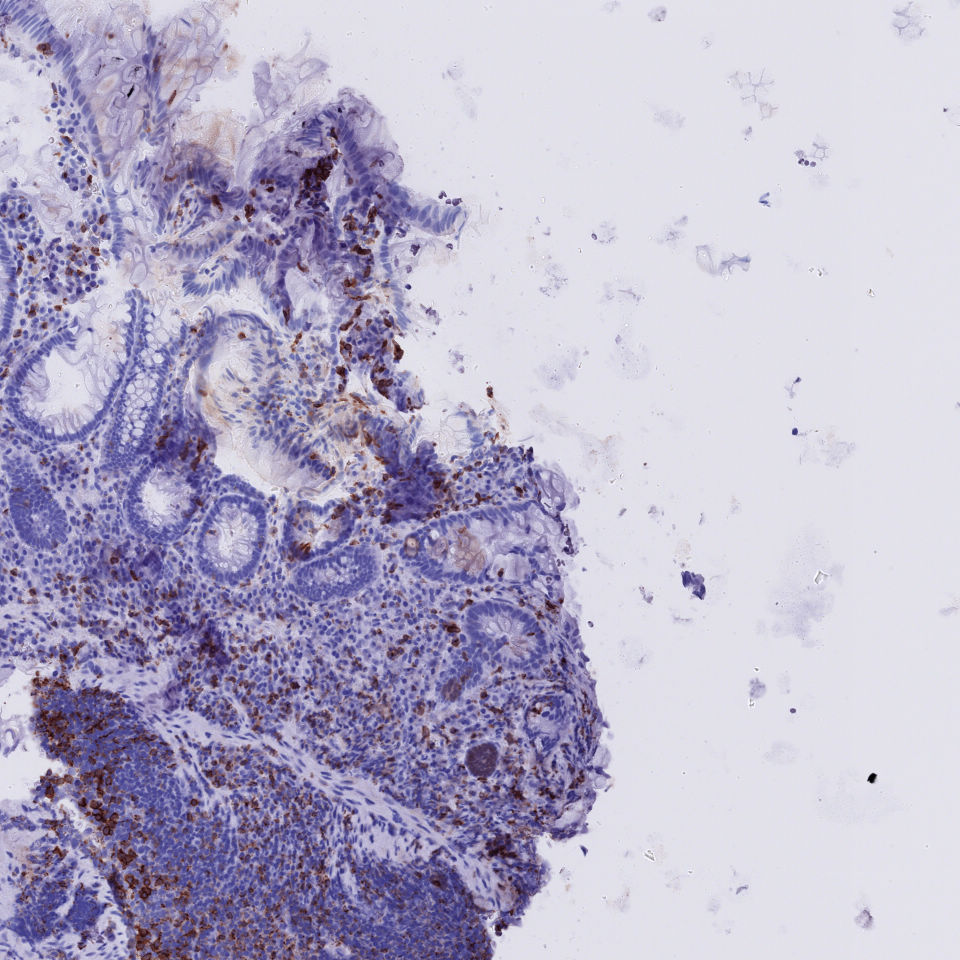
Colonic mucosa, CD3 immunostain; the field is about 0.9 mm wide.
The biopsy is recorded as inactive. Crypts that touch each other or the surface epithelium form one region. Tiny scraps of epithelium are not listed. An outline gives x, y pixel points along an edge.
Epithelium makes up about 35% of the tissue, in 8 regions, 2 cut by the border.
Epithelium:
0,0 0,28 57,72 80,112 103,183 110,252 130,285 116,304 129,318 111,320 105,335 95,325 98,301 80,296 80,311 13,372 4,391 8,413 54,445 85,441 111,415 99,466 112,478 135,470 124,504 130,528 149,541 174,541 202,503 204,469 175,440 152,449 170,376 192,342 173,423 212,447 213,427 236,438 246,460 264,460 273,481 293,495 281,541 301,600 328,605 366,592 382,573 378,552 349,544 356,520 345,501 317,502 341,479 331,454 359,441 388,477 389,523 416,520 444,499 452,465 466,469 483,457 478,415 461,402 442,420 456,450 448,461 435,440 369,409 310,437 262,405 268,323 208,300 251,290 288,332 326,330 335,339 362,299 367,274 340,246 342,213 349,203 374,201 383,222 378,264 406,322 407,234 455,234 469,210 401,183 404,164 387,146 382,118 350,90 301,108 259,145 230,115 196,113 222,54 218,30 204,18 154,21 122,0 60,23 47,0; excluding 53,353 71,367 79,367 82,377 87,381 88,401 82,403 79,410 66,408 58,413 47,414 41,407 48,401 51,391 46,361; excluding 240,252 238,258 225,263 212,278 206,278 198,272 198,267 227,244 230,244; excluding 340,147 351,190 337,200 331,216 301,211 293,219 288,239 279,251 263,238 245,232 243,219 255,210 263,191 293,187 304,162 312,154 322,151 330,141
0,223 0,354 10,338 17,317 19,277 10,244
9,453 4,468 10,479 10,514 17,533 29,546 52,551 68,534 67,516 28,454
224,473 220,480 233,494 219,498 196,536 195,557 204,575 232,586 249,580 268,539 263,504 267,494 237,475
572,485 539,465 526,474 530,499 440,518 408,534 399,554 413,575 550,591 560,582
540,621 504,600 472,605 463,624 467,643 447,656 439,677 439,701 449,703 493,673 529,673 540,668 550,654 550,639
492,742 474,745 466,753 465,765 468,771 478,779 491,777 499,765 500,754 496,745
565,694 547,691 526,706 523,729 538,763 545,761 569,729 570,700